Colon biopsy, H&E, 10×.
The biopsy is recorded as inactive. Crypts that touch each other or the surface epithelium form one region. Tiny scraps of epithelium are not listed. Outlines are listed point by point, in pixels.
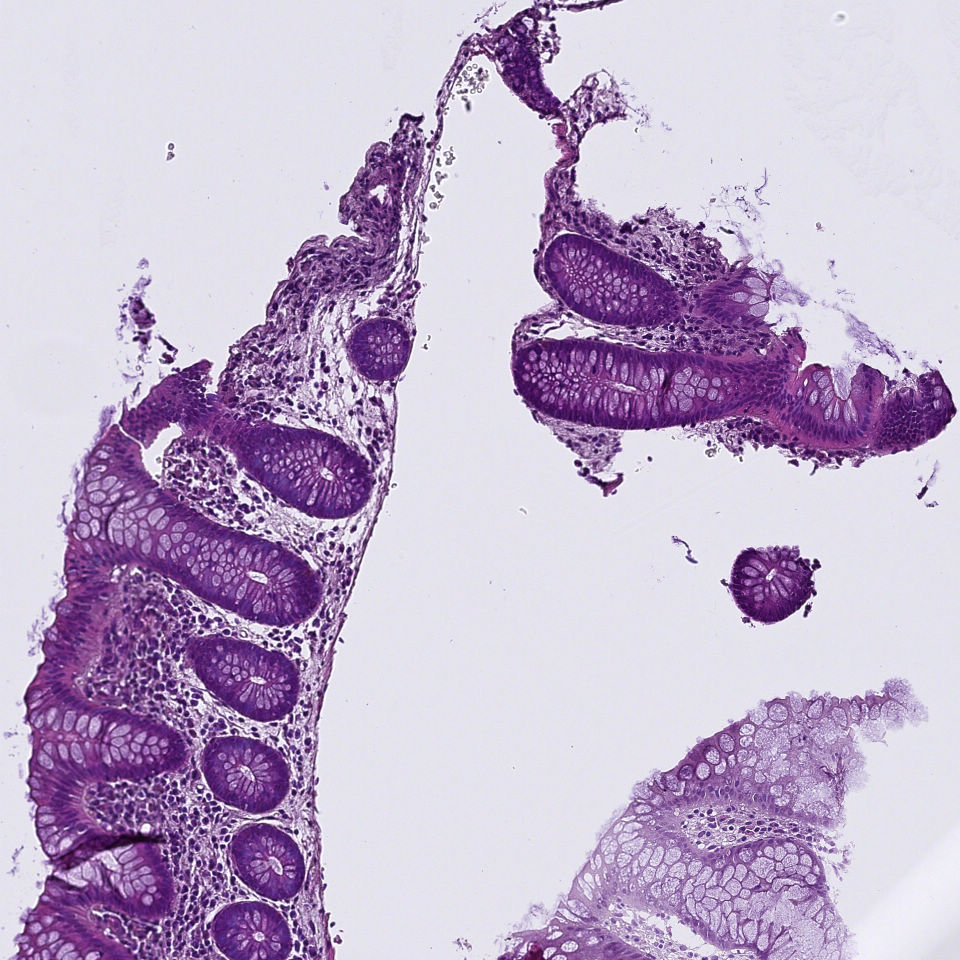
Epithelium:
(517, 16) (493, 32) (490, 42) (498, 47) (489, 57) (502, 62) (501, 75) (506, 84) (531, 109) (545, 117) (556, 111) (560, 102) (543, 82) (540, 55) (534, 50) (539, 43) (538, 29) (529, 29) (522, 17)
(545, 253) (543, 267) (554, 291) (593, 322) (652, 328) (679, 312) (676, 291) (667, 280) (593, 239) (566, 234)
(206, 361) (170, 375) (126, 410) (83, 462) (66, 527) (66, 595) (44, 634) (44, 660) (24, 697) (32, 743) (29, 796) (52, 868) (25, 917) (13, 959) (134, 959) (93, 927) (89, 912) (105, 907) (157, 919) (176, 899) (154, 840) (123, 824) (116, 833) (104, 832) (84, 806) (85, 790) (96, 782) (174, 772) (188, 758) (176, 730) (91, 702) (78, 686) (119, 607) (121, 573) (146, 567) (271, 627) (306, 621) (324, 594) (315, 572) (288, 549) (213, 522) (163, 488) (145, 468) (142, 449) (172, 424) (191, 435) (210, 433) (259, 483) (313, 518) (351, 517) (372, 494) (368, 463) (337, 436) (224, 418) (220, 396) (208, 392) (201, 377)
(376, 318) (367, 320) (354, 331) (348, 340) (348, 355) (359, 373) (370, 380) (383, 382) (403, 372) (413, 344) (403, 324)
(956, 412) (951, 391) (935, 370) (921, 375) (914, 389) (885, 400) (883, 376) (863, 364) (843, 396) (829, 368) (803, 365) (806, 342) (796, 329) (742, 358) (648, 352) (574, 337) (539, 339) (523, 347) (512, 365) (515, 384) (530, 405) (555, 419) (597, 428) (692, 427) (752, 415) (821, 448) (866, 446) (894, 454) (937, 436)
(697, 301) (701, 314) (718, 324) (761, 331) (768, 327) (765, 317) (775, 275) (743, 265) (711, 285)
(188, 647) (187, 660) (197, 677) (242, 715) (262, 723) (279, 721) (297, 704) (299, 671) (283, 654) (213, 636) (196, 638)
(750, 548) (736, 560) (729, 587) (740, 609) (754, 620) (768, 624) (781, 621) (811, 594) (811, 570) (792, 549)
(212, 741) (204, 751) (201, 766) (209, 787) (222, 801) (248, 813) (262, 814) (285, 799) (291, 773) (277, 751) (249, 737) (229, 736)
(908, 687) (892, 680) (863, 697) (775, 697) (761, 704) (761, 718) (749, 711) (674, 769) (636, 783) (556, 917) (498, 959) (651, 959) (605, 927) (626, 906) (676, 916) (719, 949) (776, 959) (789, 927) (765, 926) (737, 902) (745, 891) (777, 901) (794, 887) (803, 892) (790, 902) (811, 959) (831, 959) (848, 932) (812, 848) (834, 842) (829, 833) (846, 821) (844, 797) (859, 784) (852, 727) (881, 717) (900, 723) (910, 710); excluding (677, 812) (703, 806) (746, 806) (766, 813) (771, 820) (789, 820) (799, 828) (803, 838) (772, 836) (741, 845) (718, 845) (698, 850) (682, 832) (687, 826)
(246, 827) (233, 838) (231, 847) (242, 881) (270, 899) (289, 900) (301, 890) (307, 870) (299, 846) (272, 825)
(216, 916) (213, 938) (230, 959) (288, 957) (293, 945) (287, 921) (272, 907) (255, 901) (240, 902)
Epithelium makes up about 50% of the tissue, in 12 regions, 3 cut by the border.